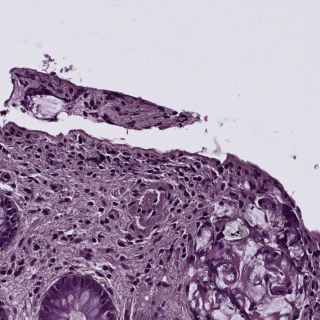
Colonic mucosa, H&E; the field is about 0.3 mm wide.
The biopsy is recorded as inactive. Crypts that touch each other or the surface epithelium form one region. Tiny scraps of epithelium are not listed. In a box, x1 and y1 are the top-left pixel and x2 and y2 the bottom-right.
Epithelium:
x1=0 y1=192 x2=22 y2=253
x1=183 y1=198 x2=312 y2=319
x1=38 y1=274 x2=118 y2=319
Epithelium makes up about 25% of the tissue, in 3 regions, 3 cut by the border.